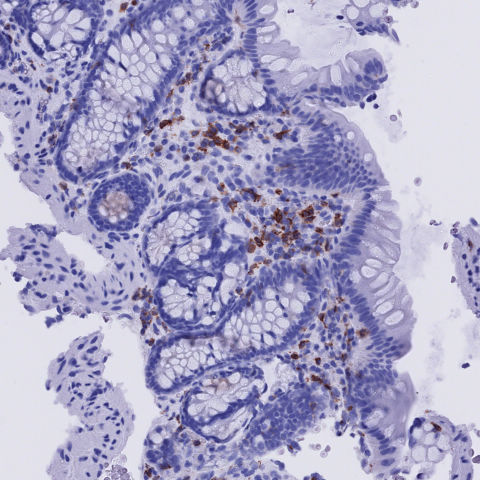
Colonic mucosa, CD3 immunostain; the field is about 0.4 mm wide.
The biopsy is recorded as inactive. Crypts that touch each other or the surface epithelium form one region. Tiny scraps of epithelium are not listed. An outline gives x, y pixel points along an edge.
Epithelium:
0,0 0,15 12,17 22,27 31,48 41,57 51,54 59,59 80,59 95,40 103,19 98,0
111,31 57,142 55,164 65,179 86,182 116,165 162,105 190,49 238,23 240,45 201,73 199,97 224,117 295,119 303,140 277,161 282,183 354,202 348,229 327,259 277,265 251,286 246,250 223,230 214,200 166,209 147,227 141,257 156,280 157,311 181,332 150,353 148,386 166,395 190,385 181,406 184,423 208,440 234,438 266,387 265,372 249,361 294,343 315,317 330,274 360,325 361,352 345,400 373,448 375,478 400,478 400,446 406,442 411,449 422,446 433,463 447,452 461,455 468,436 449,419 429,415 408,423 415,391 409,375 394,364 412,349 413,302 394,272 400,246 384,234 397,239 401,223 378,208 392,202 388,191 379,190 387,182 369,143 334,111 377,89 386,72 382,57 372,50 350,53 340,85 332,82 328,66 308,68 308,77 293,85 287,70 268,68 299,54 279,39 277,0 157,0
348,0 343,16 352,27 364,35 379,35 392,40 398,38 394,31 389,30 393,21 390,16 372,17 369,10 380,2 401,7 410,0
145,178 127,174 104,182 91,197 88,206 91,221 103,230 127,231 136,225 151,201 151,189
320,394 306,387 292,389 265,405 242,439 246,451 251,455 263,455 307,433 323,410
Epithelium makes up about 50% of the tissue, in 5 regions, 3 cut by the border.